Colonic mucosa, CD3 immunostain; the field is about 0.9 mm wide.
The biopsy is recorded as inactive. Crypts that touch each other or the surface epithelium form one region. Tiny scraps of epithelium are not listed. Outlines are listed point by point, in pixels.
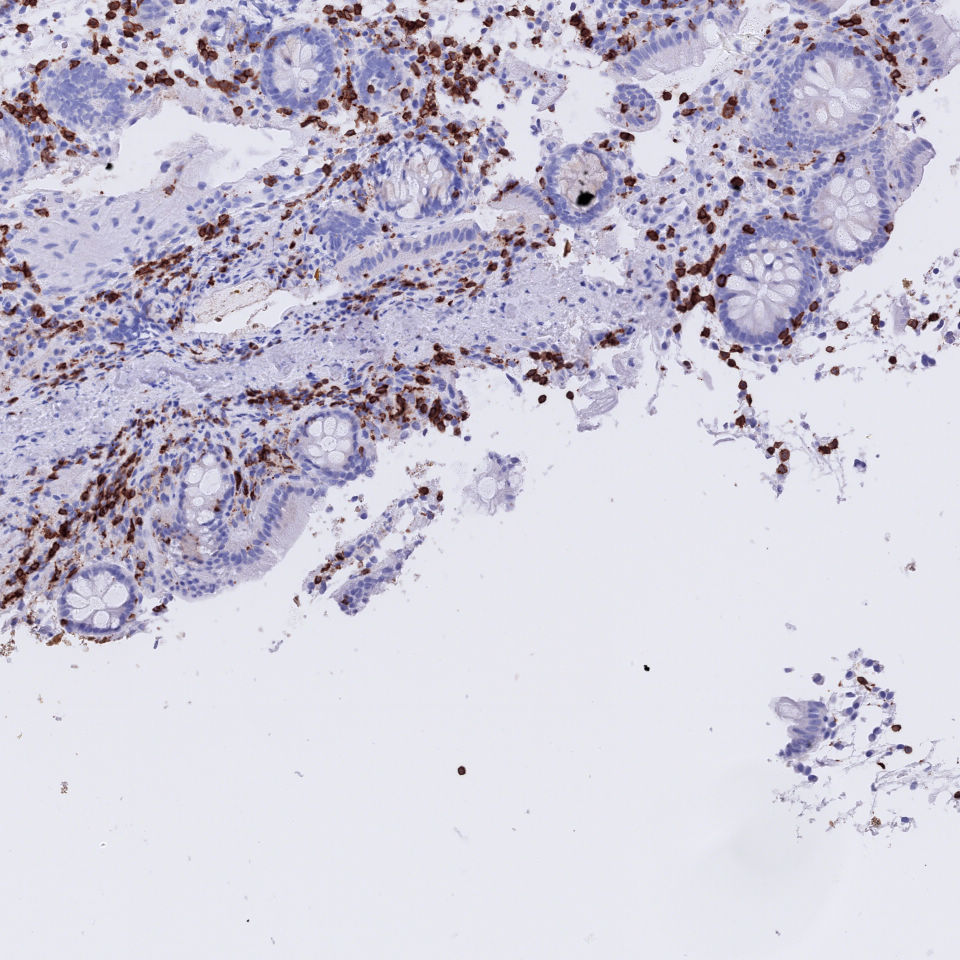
Epithelium:
0,111 0,181 21,179 32,167 32,153 22,130
64,65 45,90 46,103 68,124 85,132 121,129 129,119 127,80 91,60 73,59
138,18 147,27 158,24 177,0 136,0
240,0 238,20 244,41 255,45 266,40 262,80 272,103 287,114 309,113 329,95 337,72 329,34 309,24 290,22 301,0
370,50 362,59 360,97 366,104 392,103 405,92 405,73 393,56
744,0 622,0 644,12 702,6 704,10 679,28 652,33 608,66 616,86 609,108 600,112 603,118 628,133 652,130 660,121 661,107 656,97 633,79 646,82 658,73 673,75 699,67 706,52 720,44 725,46 738,33 749,12
857,45 812,43 783,67 760,106 756,148 793,165 840,153 812,178 799,203 798,225 762,215 747,222 722,254 715,272 717,318 736,344 770,347 797,328 821,285 817,249 862,263 884,248 899,206 919,187 937,153 921,136 906,143 887,120 891,95 885,76
786,0 820,20 829,20 847,0
919,2 907,12 905,21 913,31 928,76 939,80 959,65 959,30 928,2
317,228 338,268 337,280 342,284 356,284 394,264 436,256 489,237 475,220 463,219 422,236 387,240 375,220 347,209 331,211
428,132 389,143 368,173 377,208 399,225 445,219 466,193 455,155
615,170 594,146 574,144 551,158 539,187 510,180 490,203 514,208 521,221 544,218 580,229 601,218 609,209 616,184
361,423 331,407 298,424 287,446 314,481 273,487 247,523 248,534 238,538 226,518 235,473 219,447 200,443 185,458 174,510 156,531 161,549 184,570 225,585 260,578 293,546 330,486 342,488 372,468; excluding 216,469 219,475 220,488 218,491 210,495 206,495 199,489 199,485 206,472 212,469
490,451 484,457 486,467 483,474 485,477 493,479 500,486 494,494 494,503 502,507 506,512 512,511 517,497 513,485 516,469 521,465 521,460 516,456 508,454 504,456
132,578 118,566 102,561 79,569 66,580 59,595 59,624 83,635 106,636 122,631 135,617 139,602; excluding 122,584 128,593 126,601 118,607 109,606 104,601 104,596 112,586 115,586 117,584
410,550 403,547 391,551 379,568 347,582 335,597 340,610 347,616 355,616 365,608 372,595 382,594 388,584 397,585 404,563 411,556
783,697 775,706 778,716 791,722 788,728 790,741 783,755 787,760 803,759 821,740 826,707 820,700
Epithelium makes up about 25% of the tissue, in 17 regions, 6 cut by the border.